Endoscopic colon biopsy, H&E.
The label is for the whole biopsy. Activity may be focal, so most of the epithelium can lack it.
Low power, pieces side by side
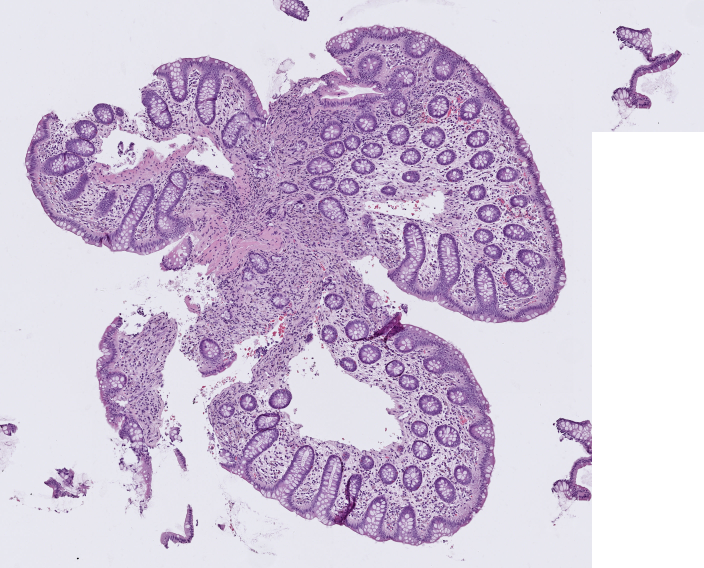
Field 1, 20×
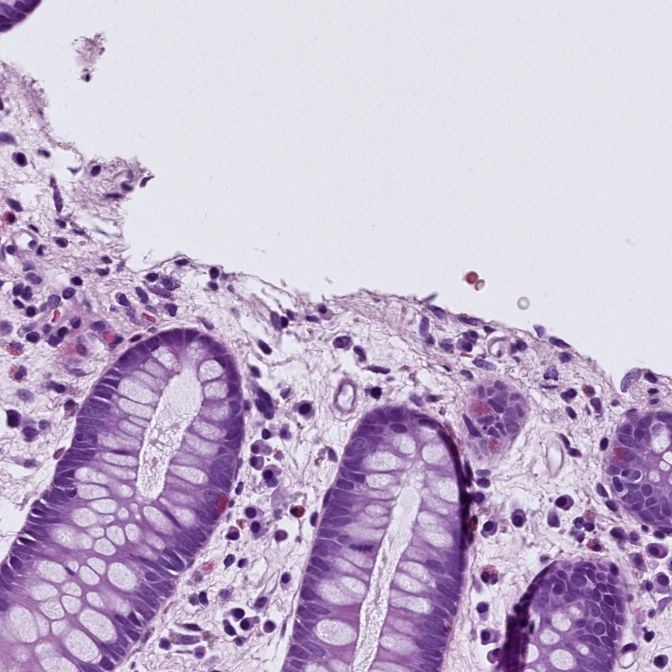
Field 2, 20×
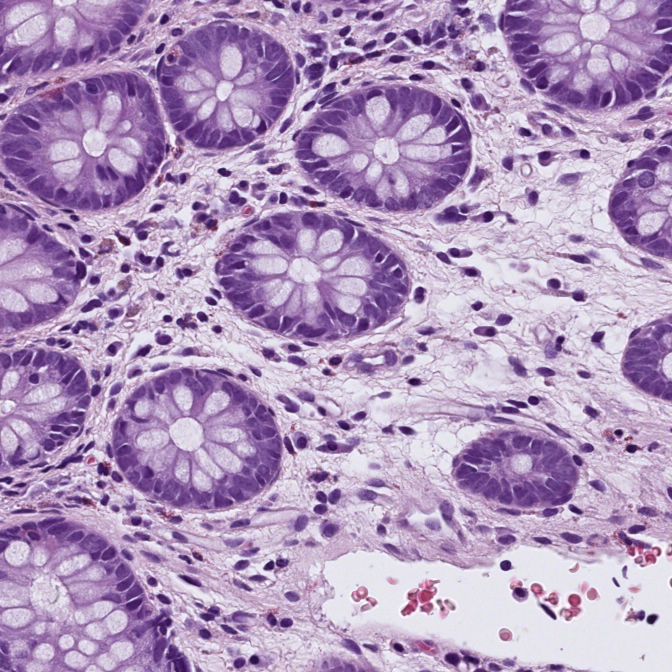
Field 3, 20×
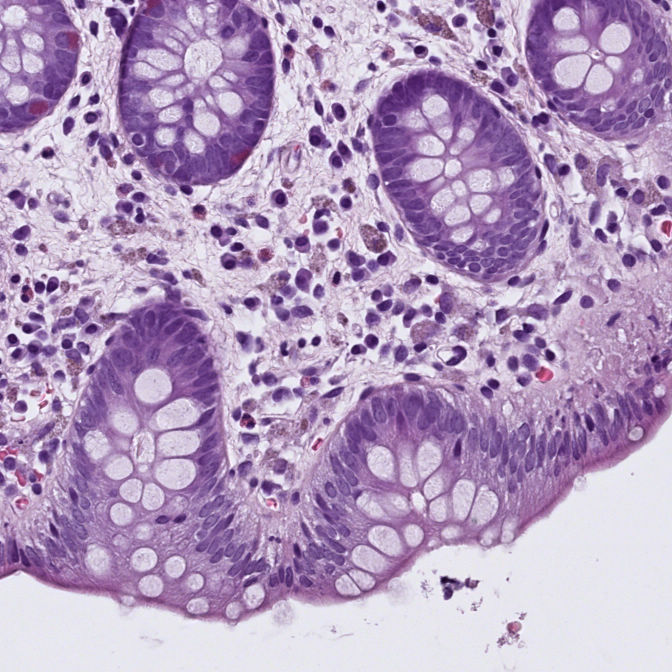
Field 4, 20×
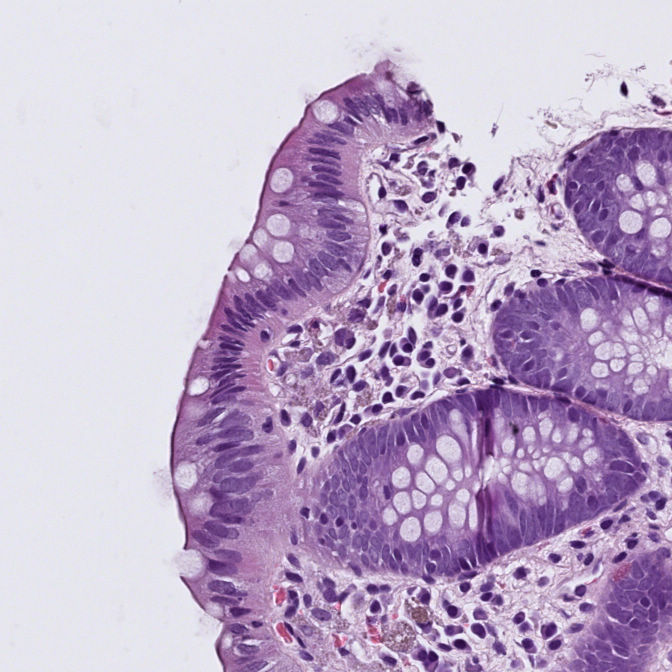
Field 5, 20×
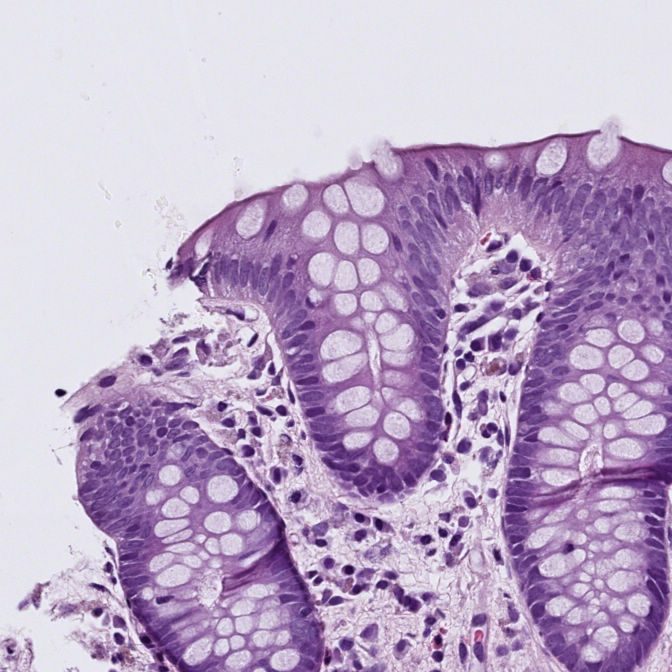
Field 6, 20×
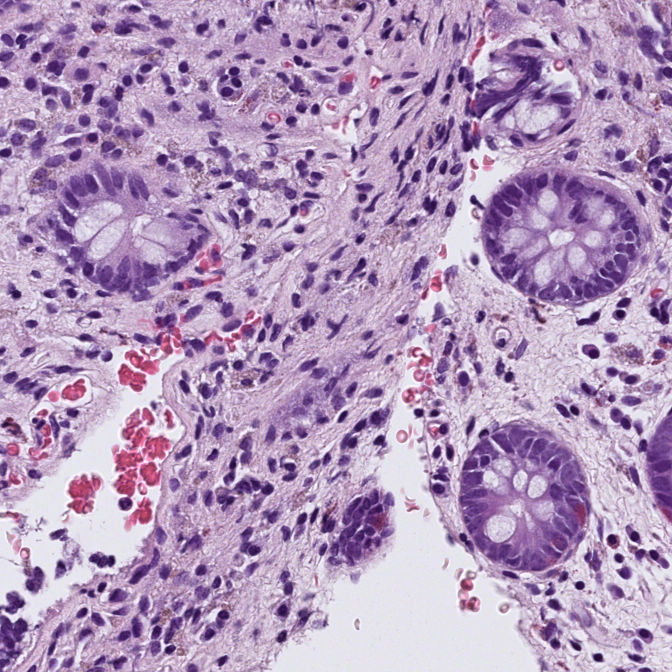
Colonic mucosa without active inflammation.